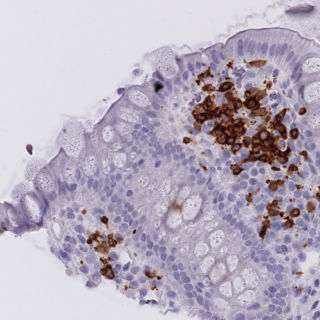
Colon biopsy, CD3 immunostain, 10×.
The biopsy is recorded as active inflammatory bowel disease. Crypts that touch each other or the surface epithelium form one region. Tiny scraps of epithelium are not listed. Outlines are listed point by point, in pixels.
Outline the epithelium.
(319, 22) (310, 34) (249, 27) (196, 50) (167, 45) (149, 53) (150, 72) (0, 202) (0, 236) (21, 237) (60, 208) (80, 206) (163, 276) (190, 317) (283, 319) (292, 304) (288, 269) (207, 161) (176, 136) (169, 109) (226, 68) (274, 65) (293, 84) (301, 141) (319, 170)
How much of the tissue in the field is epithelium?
About 55%.